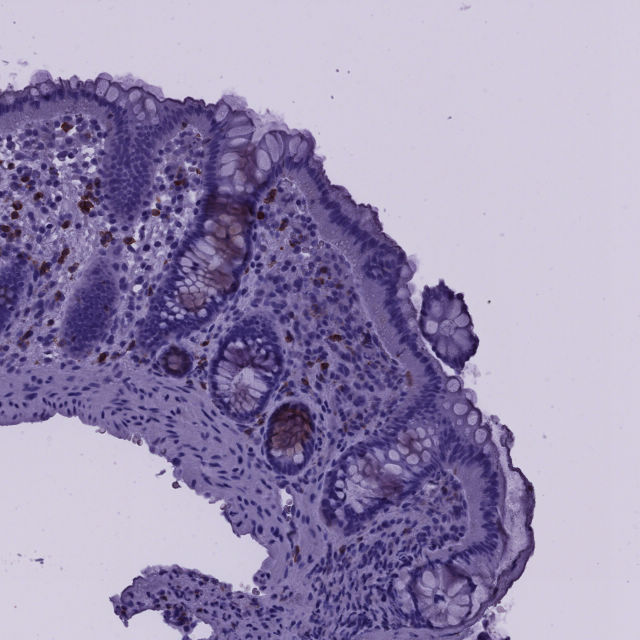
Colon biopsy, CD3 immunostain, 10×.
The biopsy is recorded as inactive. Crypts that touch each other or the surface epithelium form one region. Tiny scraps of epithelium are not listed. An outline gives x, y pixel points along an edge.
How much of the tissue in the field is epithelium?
About 45%.
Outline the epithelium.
0,88 0,136 67,114 100,123 103,195 123,223 137,220 149,204 162,149 185,131 202,137 203,194 138,326 136,344 145,355 217,319 249,268 252,217 263,197 284,180 297,186 321,236 350,262 368,315 402,367 407,386 378,431 345,451 327,474 319,515 333,534 349,538 439,474 451,472 468,504 467,537 450,551 395,573 385,594 400,621 439,637 461,638 534,553 537,505 533,483 522,471 505,467 493,427 462,377 479,351 464,295 442,282 419,293 416,266 377,213 332,181 314,136 296,127 266,128 232,95 216,102 180,99 107,73 55,78 44,70 22,88
116,246 91,261 70,297 59,346 73,359 86,358 106,336 116,311 122,258
19,261 14,261 0,270 0,336 18,310 29,284 27,268
183,345 172,346 160,354 158,365 167,377 185,378 191,374 194,367 194,360 190,351
266,312 234,326 219,343 209,369 214,405 236,422 250,422 265,411 284,368 279,330
286,403 273,414 268,423 264,450 274,470 283,475 293,475 305,469 314,455 315,425 307,407